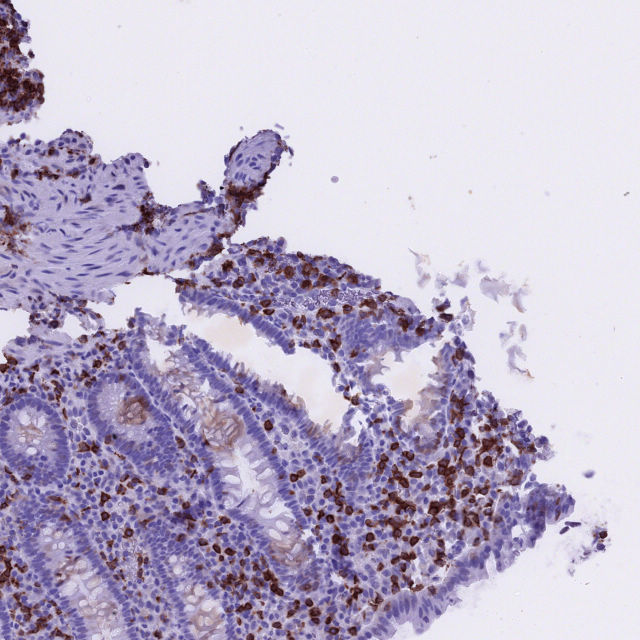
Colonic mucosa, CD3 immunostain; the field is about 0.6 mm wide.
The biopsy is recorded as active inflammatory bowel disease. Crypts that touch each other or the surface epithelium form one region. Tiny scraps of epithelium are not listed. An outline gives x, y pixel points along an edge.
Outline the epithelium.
(137, 308) (130, 342) (136, 378) (108, 371) (91, 383) (86, 396) (91, 425) (148, 475) (170, 478) (180, 465) (165, 416) (170, 415) (194, 447) (218, 507) (246, 529) (281, 581) (298, 592) (317, 591) (327, 569) (287, 469) (251, 411) (210, 366) (287, 418) (351, 491) (371, 477) (375, 443) (369, 428) (350, 442) (353, 409) (346, 409) (334, 431) (314, 421) (283, 384) (263, 379) (239, 361) (232, 364) (229, 353) (186, 336) (183, 324) (167, 325) (163, 313) (154, 317)
(177, 286) (178, 300) (183, 307) (205, 317) (211, 317) (219, 313) (228, 318) (235, 317) (241, 324) (250, 325) (260, 336) (278, 346) (284, 353) (292, 354) (294, 352) (294, 342) (254, 310) (186, 282)
(355, 314) (342, 328) (344, 353) (352, 374) (363, 390) (388, 401) (396, 432) (415, 452) (430, 458) (442, 443) (446, 425) (445, 407) (455, 378) (457, 357) (451, 344) (446, 342) (432, 355) (435, 370) (428, 375) (431, 380) (415, 399) (396, 399) (384, 383) (374, 382) (373, 378) (387, 369) (384, 361) (389, 353) (400, 362) (403, 352) (438, 339) (442, 324) (434, 321) (427, 327) (418, 326) (411, 330) (375, 325) (364, 315)
(22, 397) (0, 415) (0, 452) (24, 478) (41, 486) (56, 484) (64, 478) (70, 460) (65, 426) (50, 405) (33, 396)
(23, 498) (13, 510) (23, 554) (75, 639) (141, 639) (130, 603) (81, 523)
(575, 500) (569, 494) (548, 486) (541, 486) (524, 498) (505, 495) (497, 506) (489, 536) (482, 546) (459, 559) (442, 582) (420, 592) (405, 592) (389, 600) (373, 622) (352, 639) (392, 639) (406, 623) (417, 633) (426, 631) (448, 607) (461, 602) (459, 591) (462, 587) (467, 588) (487, 579) (493, 572) (502, 573) (510, 567) (522, 552) (535, 546) (548, 525) (572, 512)
(147, 520) (141, 540) (182, 639) (241, 639) (232, 609) (197, 548) (161, 520)
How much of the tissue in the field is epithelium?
About 35%.